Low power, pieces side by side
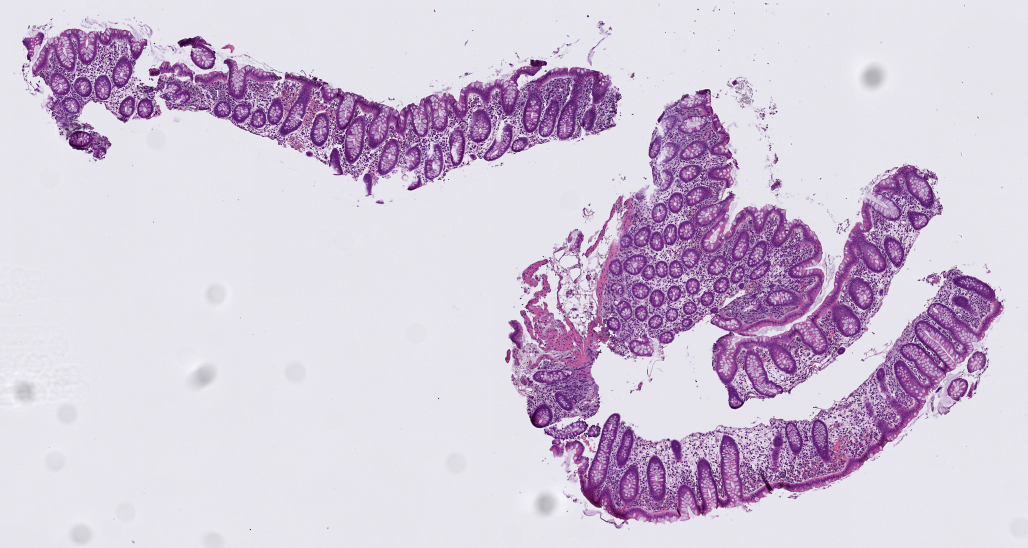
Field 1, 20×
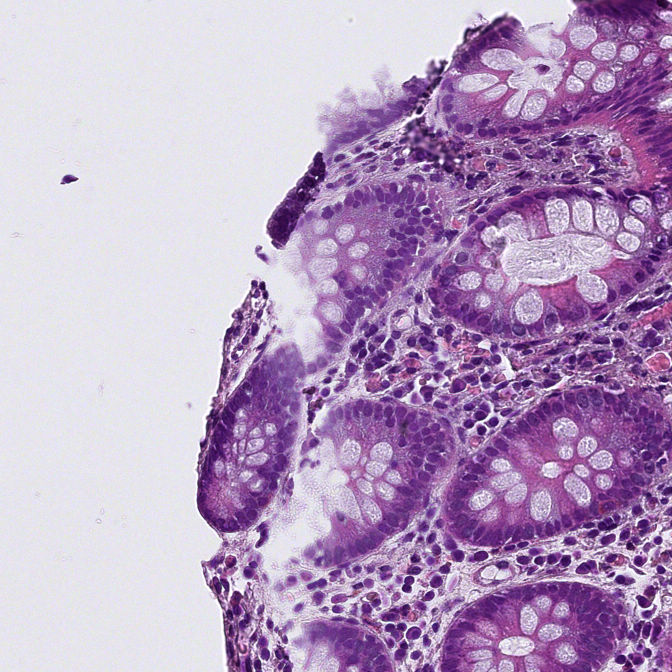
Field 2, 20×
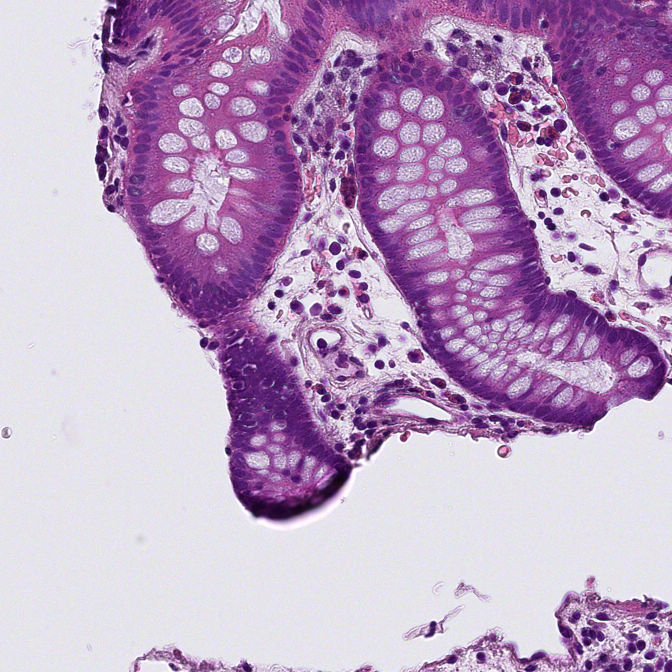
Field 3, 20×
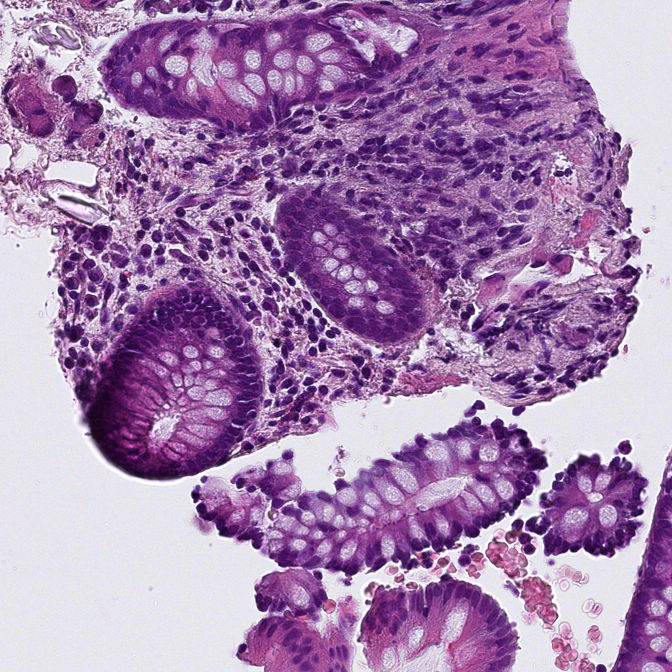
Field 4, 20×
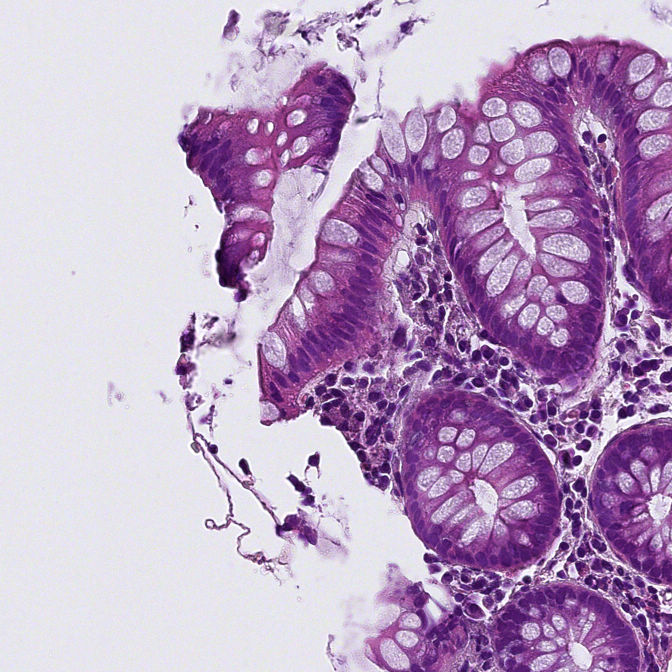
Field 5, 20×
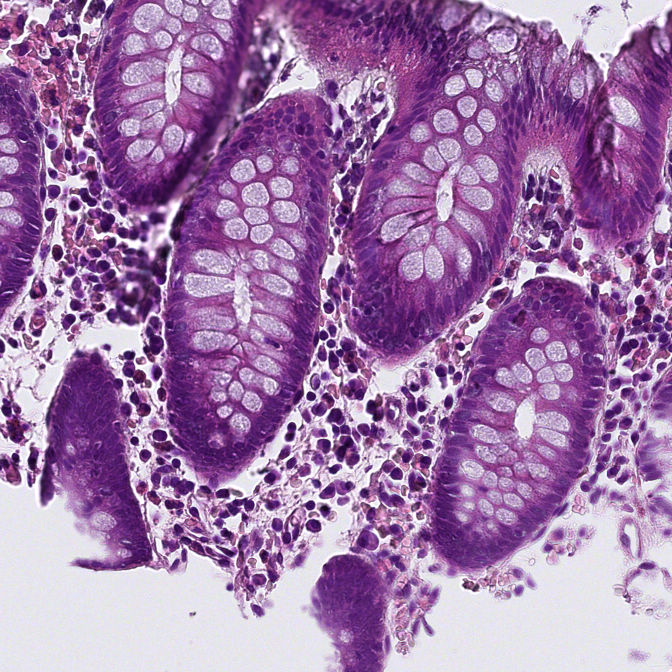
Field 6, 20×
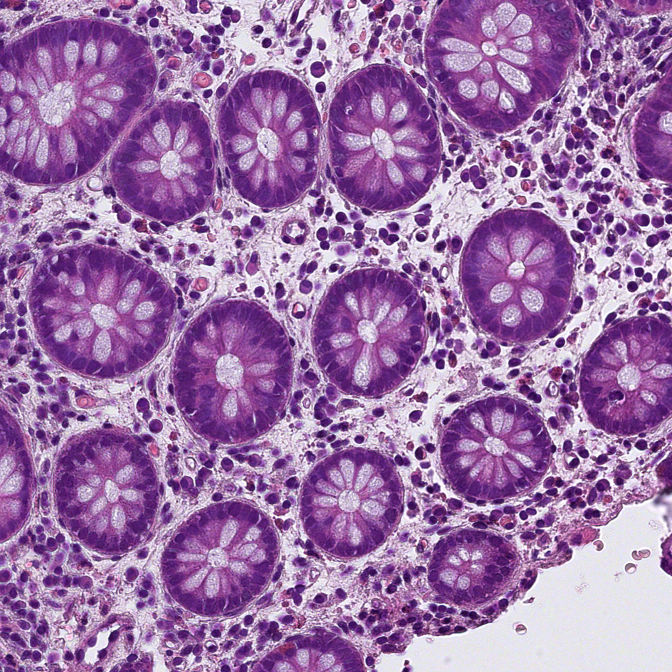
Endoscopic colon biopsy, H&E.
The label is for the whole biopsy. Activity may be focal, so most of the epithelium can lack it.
Colonic mucosa without active inflammation.